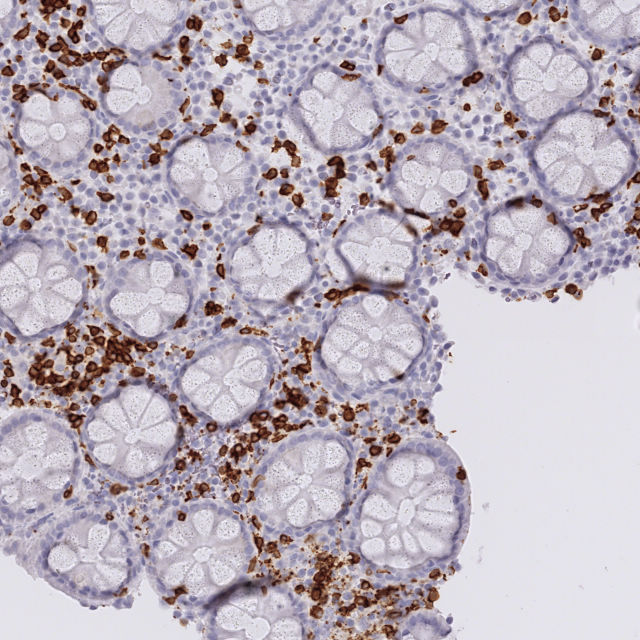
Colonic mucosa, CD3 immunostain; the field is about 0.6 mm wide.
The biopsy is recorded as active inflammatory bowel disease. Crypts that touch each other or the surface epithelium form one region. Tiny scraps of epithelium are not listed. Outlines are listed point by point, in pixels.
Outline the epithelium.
85,95 71,87 42,84 26,90 12,105 13,140 0,136 0,222 23,191 17,151 37,168 59,177 90,161 102,127
21,0 1,0 8,0 10,5 0,4 0,50 19,28 22,10
81,0 100,43 97,98 107,118 138,137 176,125 189,99 171,57 196,0
231,0 244,27 258,38 281,44 307,38 325,20 335,1 286,0 282,5 275,0
325,60 301,78 289,97 287,116 303,143 317,154 353,155 385,134 389,115 375,82 358,66
534,0 454,0 455,8 430,3 401,14 375,42 377,72 388,86 409,97 447,93 482,68 470,23 507,21
551,33 518,44 500,70 509,107 533,130 524,155 546,197 507,199 487,210 478,223 478,256 485,271 513,287 540,289 573,261 577,235 557,204 609,202 639,170 632,136 592,100 598,86 594,65
569,0 569,18 583,41 621,56 637,56 638,62 629,67 629,99 639,105 639,0 627,11 616,0
28,232 17,234 0,249 0,326 19,341 34,344 61,335 86,319 91,310 92,273 60,238
143,249 108,276 103,311 112,329 139,343 156,344 191,319 198,283 172,253
181,137 165,156 169,204 199,220 243,211 258,194 260,162 253,150 228,133 201,131
298,220 267,218 227,240 226,282 255,318 294,309 321,276 317,243
446,135 420,135 390,150 383,184 389,200 347,221 332,244 349,292 321,323 313,359 336,398 361,402 405,382 430,349 426,321 402,296 420,271 417,223 449,217 470,199 479,177 473,154
263,337 227,334 184,362 169,388 151,375 128,375 90,404 79,440 46,413 11,415 0,426 0,517 33,522 61,507 83,476 83,448 98,471 129,487 165,475 187,441 177,398 221,434 249,425 272,396 280,365
21,564 78,602 107,604 141,584 131,533 115,515 94,509 75,510 51,525
459,455 439,440 410,440 374,466 355,501 355,446 325,429 293,435 257,465 250,522 213,500 160,519 147,537 148,584 164,602 199,614 202,639 316,639 301,595 255,574 252,530 314,539 349,518 345,543 363,573 413,584 456,560 467,538 471,485; excluding 243,615 247,614 252,619 263,618 266,620 270,626 267,633 260,639 248,638 242,626 248,625 250,622 246,619 244,620 242,618
452,629 439,615 424,611 408,618 387,639 450,639
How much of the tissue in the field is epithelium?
About 55%.